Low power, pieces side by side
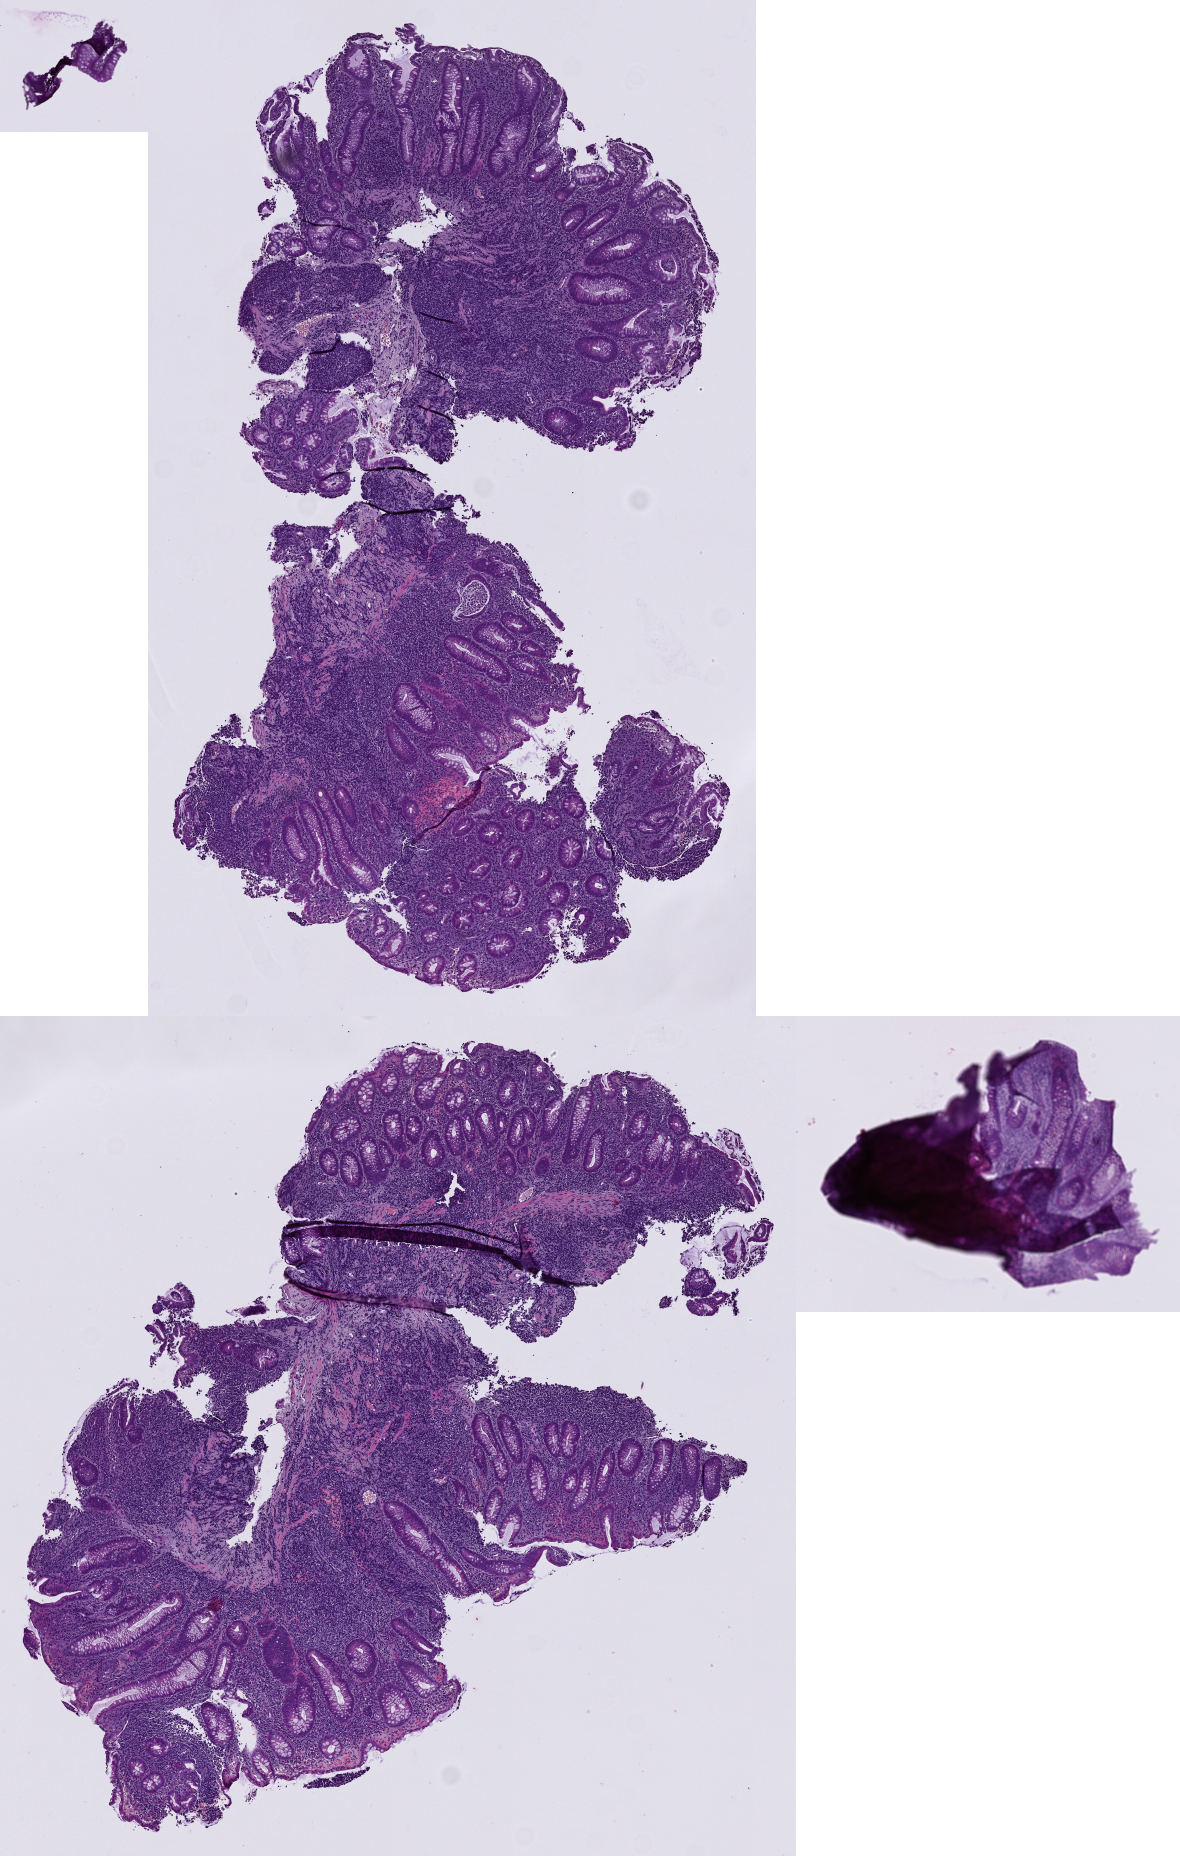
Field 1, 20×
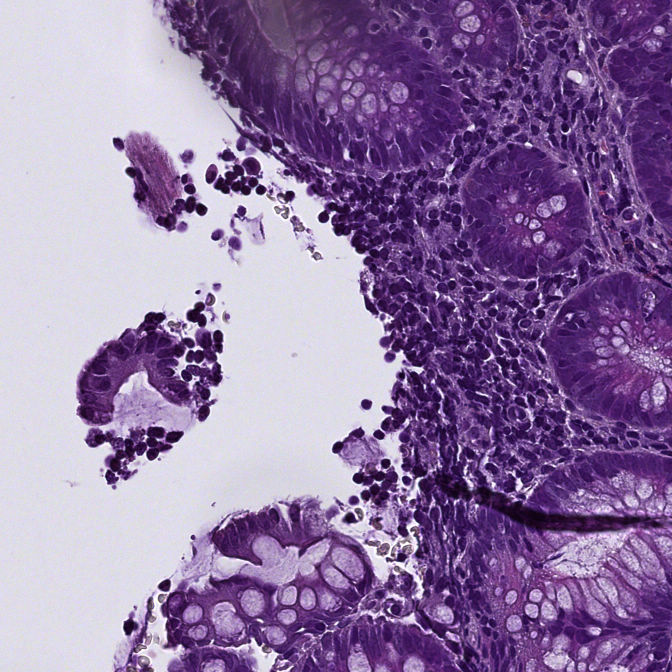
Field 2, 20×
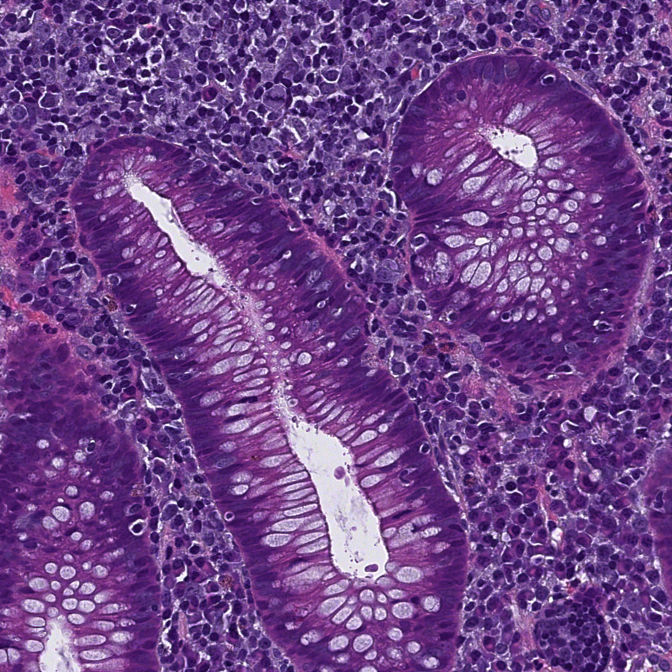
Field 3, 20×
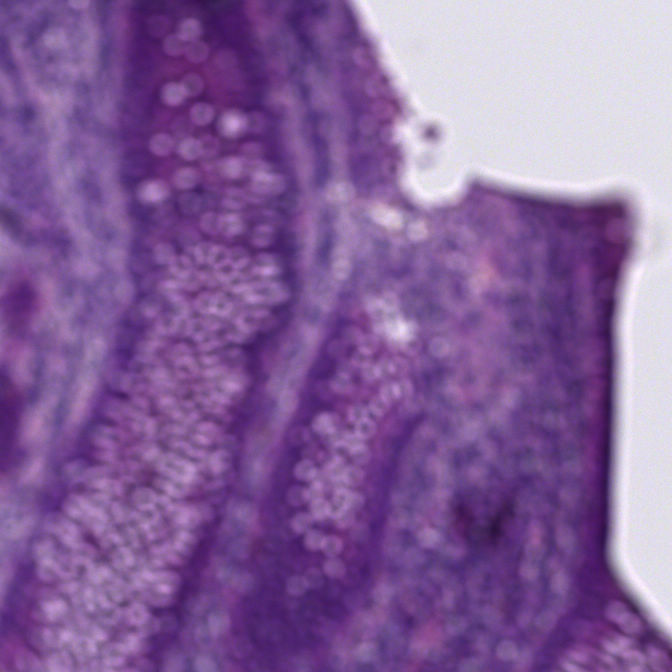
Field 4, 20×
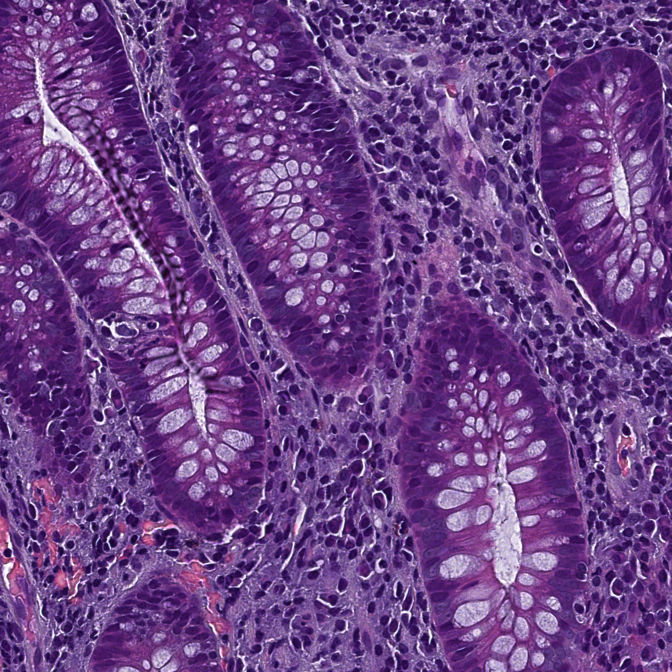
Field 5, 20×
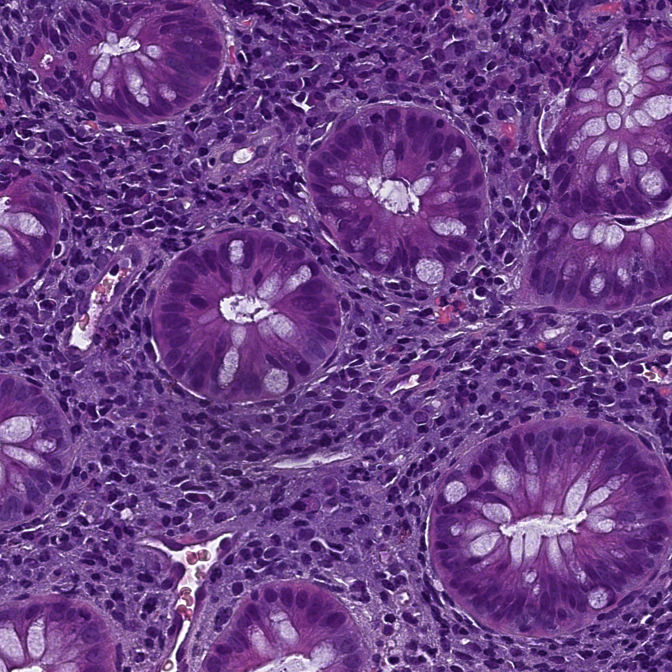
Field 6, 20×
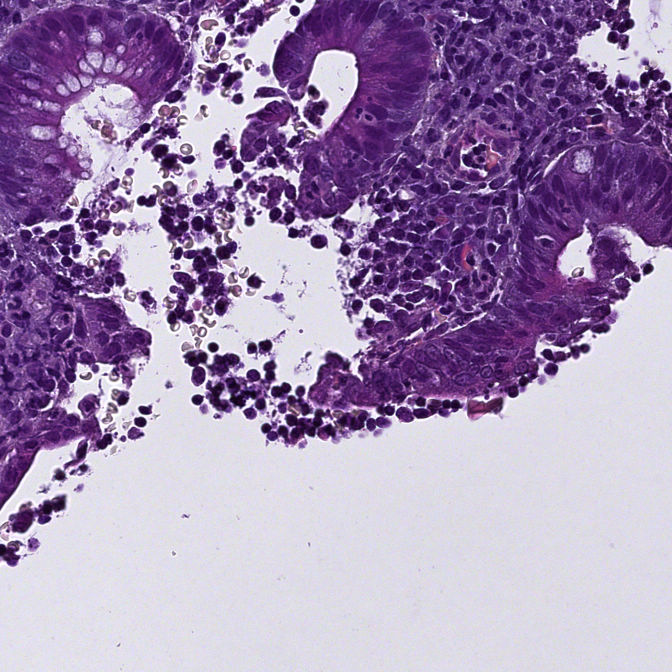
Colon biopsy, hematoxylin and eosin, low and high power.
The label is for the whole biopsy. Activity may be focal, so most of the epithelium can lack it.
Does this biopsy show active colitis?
Colonic mucosa with active inflammation (intraepithelial neutrophils), in inflammatory bowel disease.